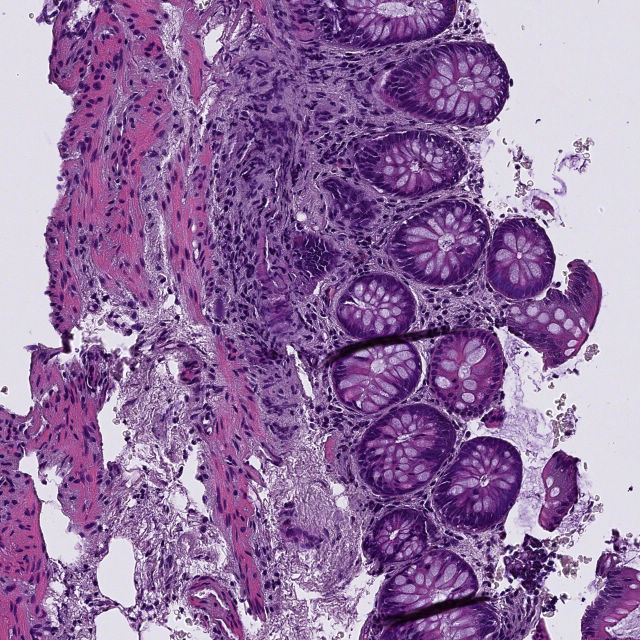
Colon biopsy, H&E, 10×.
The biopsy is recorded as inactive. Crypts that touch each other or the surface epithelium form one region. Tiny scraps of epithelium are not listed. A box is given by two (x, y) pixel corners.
Epithelium makes up about 25% of the tissue, in 12 regions, 3 cut by the border.
Epithelium:
(317, 0)-(458, 52)
(379, 40)-(511, 128)
(290, 232)-(341, 290)
(326, 180)-(376, 231)
(355, 129)-(469, 200)
(388, 199)-(603, 368)
(331, 273)-(456, 497)
(429, 327)-(507, 419)
(363, 507)-(499, 639)
(434, 437)-(524, 533)
(538, 452)-(580, 533)
(581, 554)-(639, 639)